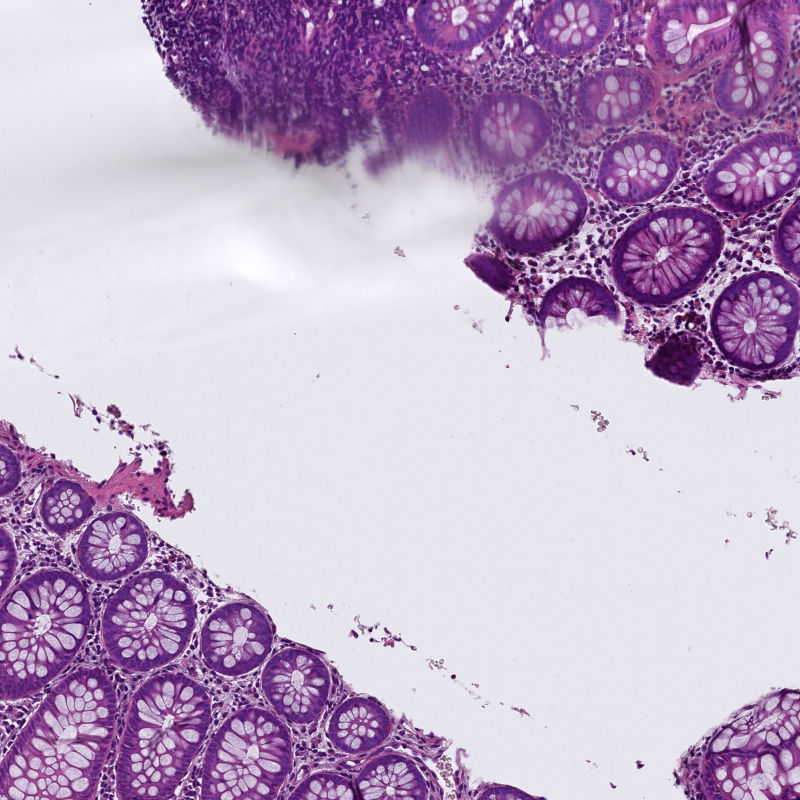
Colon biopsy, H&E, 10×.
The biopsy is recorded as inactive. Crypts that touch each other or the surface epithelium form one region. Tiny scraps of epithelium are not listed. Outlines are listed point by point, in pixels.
Epithelium makes up about 50% of the tissue, in 30 regions, 15 cut by the border.
Epithelium:
(439, 89) (429, 88) (421, 93) (402, 115) (400, 135) (409, 152) (429, 151) (445, 141) (451, 131) (455, 111) (446, 93)
(413, 24) (430, 47) (453, 56) (466, 54) (503, 26) (516, 0) (419, 0)
(487, 96) (473, 113) (470, 135) (478, 156) (503, 166) (531, 161) (552, 136) (553, 123) (548, 113) (522, 93) (502, 91)
(530, 35) (547, 53) (562, 58) (583, 55) (611, 30) (615, 9) (609, 0) (555, 0) (536, 17)
(662, 82) (657, 74) (637, 66) (603, 69) (581, 83) (575, 106) (581, 117) (600, 127) (623, 126) (657, 101)
(656, 13) (647, 42) (665, 77) (687, 78) (721, 58) (714, 97) (738, 119) (760, 114) (780, 93) (799, 0) (673, 0)
(478, 256) (472, 264) (476, 274) (495, 290) (505, 292) (514, 279) (509, 268) (504, 262) (490, 255)
(557, 170) (534, 171) (499, 190) (488, 225) (505, 248) (532, 257) (556, 249) (580, 230) (589, 205) (585, 193)
(664, 136) (639, 132) (614, 143) (605, 152) (598, 182) (609, 198) (630, 206) (651, 200) (666, 190) (677, 174) (681, 152)
(715, 217) (693, 207) (668, 207) (633, 223) (612, 252) (612, 275) (620, 291) (656, 307) (694, 292) (724, 245)
(798, 140) (789, 133) (773, 131) (736, 147) (708, 175) (705, 190) (711, 201) (744, 215) (777, 202) (799, 178)
(799, 200) (787, 212) (774, 237) (774, 252) (778, 260) (787, 270) (798, 277)
(537, 311) (538, 322) (545, 329) (562, 328) (576, 310) (590, 319) (616, 322) (620, 316) (620, 309) (608, 289) (582, 277) (562, 280) (547, 292)
(669, 341) (653, 358) (652, 369) (666, 380) (683, 385) (690, 383) (702, 366) (698, 349) (684, 340)
(767, 271) (734, 281) (710, 316) (711, 335) (724, 358) (752, 372) (782, 364) (793, 351) (799, 329) (798, 291)
(0, 443) (0, 498) (10, 494) (22, 477) (22, 469) (17, 456)
(77, 481) (63, 479) (42, 497) (40, 515) (45, 525) (55, 533) (71, 533) (87, 522) (93, 514) (93, 500) (82, 484)
(134, 514) (119, 509) (101, 514) (89, 523) (77, 547) (78, 563) (87, 576) (112, 582) (143, 564) (149, 552) (149, 537)
(73, 575) (43, 570) (19, 584) (1, 605) (1, 699) (39, 691) (86, 641) (92, 607) (86, 588)
(0, 527) (0, 598) (12, 580) (18, 563) (14, 542) (7, 531)
(163, 571) (144, 572) (131, 579) (111, 599) (103, 615) (105, 646) (126, 669) (142, 672) (176, 659) (195, 628) (198, 611) (193, 595) (185, 584)
(250, 601) (225, 605) (202, 629) (205, 662) (223, 675) (238, 676) (259, 667) (272, 649) (275, 633) (263, 610)
(101, 670) (81, 668) (50, 693) (0, 766) (0, 799) (93, 799) (118, 712) (114, 687)
(203, 686) (181, 673) (165, 673) (134, 695) (116, 765) (120, 799) (173, 795) (212, 721)
(288, 728) (274, 714) (253, 706) (230, 717) (209, 744) (200, 799) (274, 799) (293, 765)
(307, 647) (277, 654) (262, 675) (262, 689) (279, 714) (299, 725) (315, 721) (322, 714) (331, 687) (325, 664) (315, 650)
(428, 788) (412, 759) (392, 752) (373, 760) (354, 777) (332, 771) (315, 773) (290, 799) (427, 799)
(372, 697) (354, 697) (335, 711) (329, 724) (329, 736) (338, 749) (359, 755) (387, 739) (392, 729) (390, 715)
(798, 689) (768, 694) (708, 739) (702, 765) (708, 799) (799, 799)
(478, 798) (478, 799) (540, 799) (532, 794) (527, 793) (525, 791) (519, 789) (517, 787) (513, 787) (503, 784) (495, 784) (489, 786)